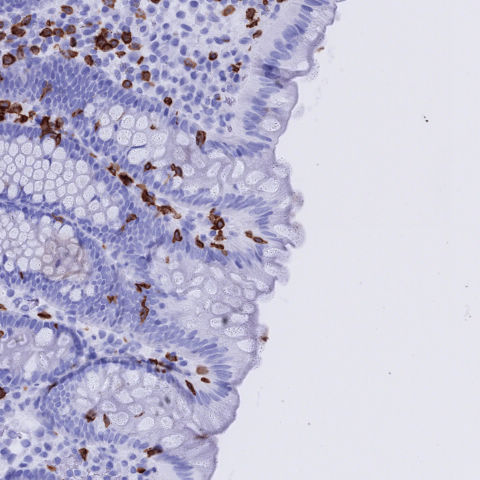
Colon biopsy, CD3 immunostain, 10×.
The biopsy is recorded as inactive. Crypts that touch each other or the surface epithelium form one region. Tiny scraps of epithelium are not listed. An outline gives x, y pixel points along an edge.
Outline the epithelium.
(348, 0) (292, 1) (254, 57) (229, 137) (68, 54) (0, 66) (0, 101) (64, 127) (0, 119) (0, 287) (179, 351) (199, 376) (185, 382) (133, 355) (86, 361) (75, 328) (0, 307) (0, 383) (40, 388) (28, 411) (38, 426) (152, 458) (166, 479) (212, 479) (218, 436) (267, 338) (258, 302) (305, 240) (303, 196) (276, 157) (295, 79) (312, 74); excluding (101, 158) (103, 157) (108, 160) (114, 167) (120, 169) (149, 191) (162, 194) (174, 202) (195, 211) (207, 211) (233, 218) (243, 228) (245, 239) (234, 246) (229, 246) (225, 244) (207, 244) (200, 238) (190, 236) (170, 218) (144, 204) (129, 186) (110, 170)
(0, 13) (38, 11) (55, 0) (0, 0)
(1, 479) (71, 479) (44, 467) (15, 468) (8, 471)
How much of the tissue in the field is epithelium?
About 70%.